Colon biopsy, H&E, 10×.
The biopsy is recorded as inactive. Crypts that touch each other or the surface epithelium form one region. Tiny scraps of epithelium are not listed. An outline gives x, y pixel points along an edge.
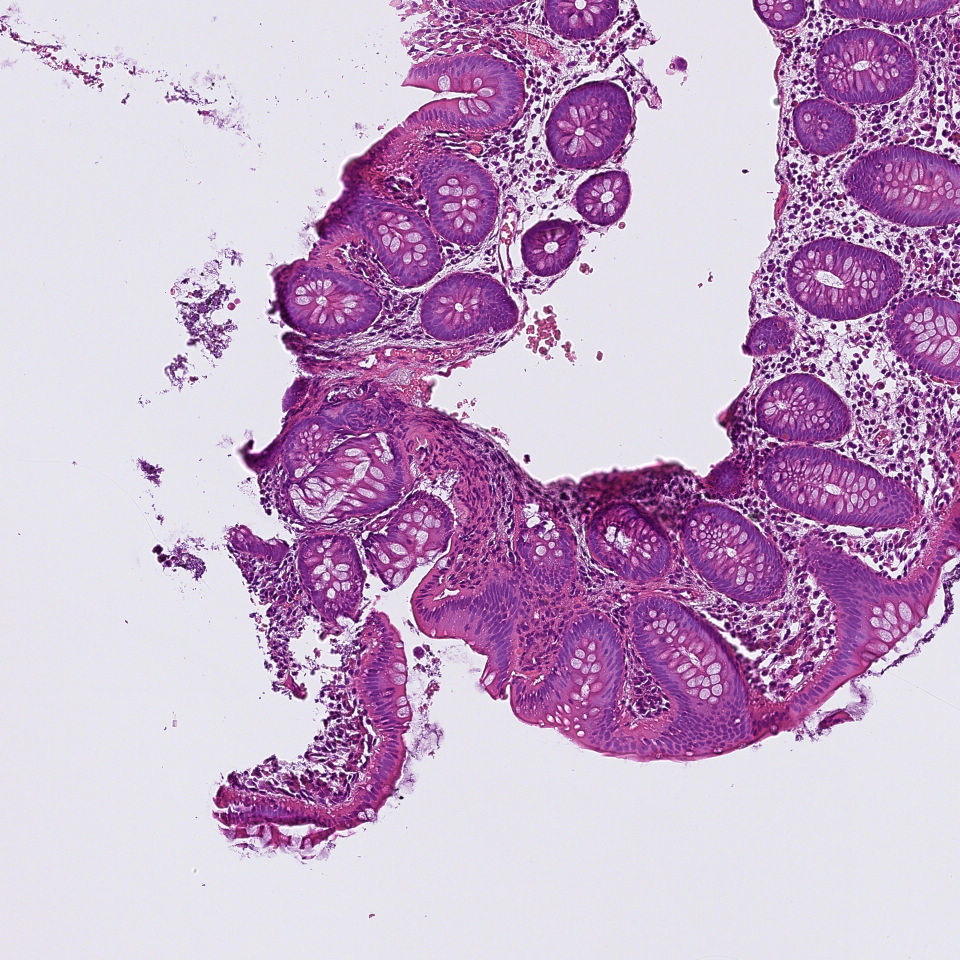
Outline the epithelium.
516,67 478,52 434,57 412,67 409,86 457,95 423,105 346,167 342,194 317,224 318,240 308,257 284,266 275,277 273,308 285,323 335,340 365,331 375,320 380,298 340,270 336,252 346,243 369,245 402,286 414,288 434,278 444,263 439,244 423,217 382,195 383,171 412,155 424,132 483,134 507,125 526,95
450,0 461,8 481,13 504,11 526,0
544,12 551,28 573,41 589,40 609,29 618,14 620,0 545,0
622,88 600,80 585,83 566,94 545,126 546,145 555,161 573,170 583,170 616,155 634,120 633,108
752,0 760,19 777,31 795,27 806,14 806,0
794,109 794,133 810,153 825,157 855,140 858,130 855,119 844,108 822,99 807,99
821,46 815,63 818,82 827,94 849,105 894,101 916,83 918,67 908,47 879,30 846,30
824,0 829,8 841,18 878,21 892,25 935,16 959,2 959,0
425,156 418,167 419,185 436,231 465,247 483,242 495,227 500,207 492,176 460,154 439,151
568,221 543,220 523,236 521,255 526,267 535,275 542,277 556,275 567,269 574,261 581,236 576,227
612,169 589,177 577,189 574,205 584,219 609,228 623,217 632,194 627,174
788,261 791,298 813,316 833,322 880,310 904,277 900,265 886,254 838,238 815,240
846,173 850,196 887,221 916,229 959,224 959,164 941,154 892,144 863,156
307,378 301,377 296,380 286,392 282,400 283,412 288,413 309,391 310,382
420,306 423,327 444,342 505,332 516,324 520,313 503,285 482,273 456,272 427,293
786,320 781,317 767,317 758,321 747,335 744,345 746,353 763,357 776,354 788,347 794,338 794,331
762,393 757,424 790,442 766,458 760,476 776,504 832,526 890,531 912,524 921,506 911,489 857,459 799,444 835,441 851,428 846,403 829,385 795,373
904,301 887,323 894,349 916,369 959,384 959,303 928,293
378,403 354,398 293,420 246,463 258,472 281,464 283,502 301,525 338,526 382,513 401,499 412,473
959,481 950,513 905,577 886,578 837,547 816,542 807,547 809,568 835,608 836,643 811,677 783,701 755,699 731,645 692,608 660,593 641,596 630,615 632,640 668,698 668,710 661,720 635,724 623,705 625,651 606,616 591,611 575,618 547,673 534,681 517,671 517,623 525,597 509,576 445,594 462,541 450,509 431,493 410,495 386,529 367,539 365,562 351,538 332,530 301,542 297,567 319,613 336,623 356,617 365,562 390,587 429,565 411,599 419,630 440,640 462,640 485,656 482,686 492,698 508,700 520,720 557,729 583,748 611,757 692,762 797,728 921,625 945,564 959,557
518,485 514,489 517,553 538,586 564,589 573,582 577,570 574,530 550,502
593,514 586,527 589,549 618,578 645,584 662,577 671,567 674,557 670,536 643,508 616,500
682,517 679,537 683,552 701,577 743,604 757,604 780,593 789,565 774,543 744,516 722,504 697,502
735,460 726,460 719,464 711,472 707,480 712,490 726,497 740,491 746,480 744,467
387,615 373,612 365,617 363,626 369,650 357,688 370,716 377,745 351,801 338,809 325,809 300,800 254,795 221,786 214,801 226,810 213,812 213,815 228,827 223,829 228,838 261,839 277,848 281,842 291,844 291,836 283,835 280,826 307,825 311,830 302,838 300,848 304,849 306,845 312,847 336,832 373,821 394,794 407,755 404,735 409,730 413,711 407,693 409,667 400,632
229,530 229,540 237,550 255,557 279,559 286,553 287,547 284,543 275,539 259,538 244,525
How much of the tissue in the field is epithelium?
About 50%.